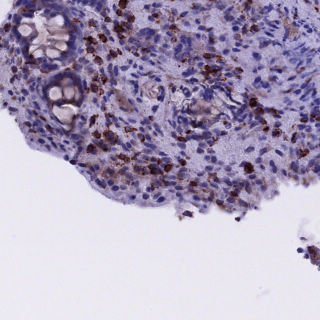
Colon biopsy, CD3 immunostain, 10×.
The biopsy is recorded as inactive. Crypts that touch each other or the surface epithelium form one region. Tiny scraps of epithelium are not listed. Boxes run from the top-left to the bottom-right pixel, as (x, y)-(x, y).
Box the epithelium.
(11, 0)-(87, 139)
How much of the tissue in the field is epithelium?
About 10%.